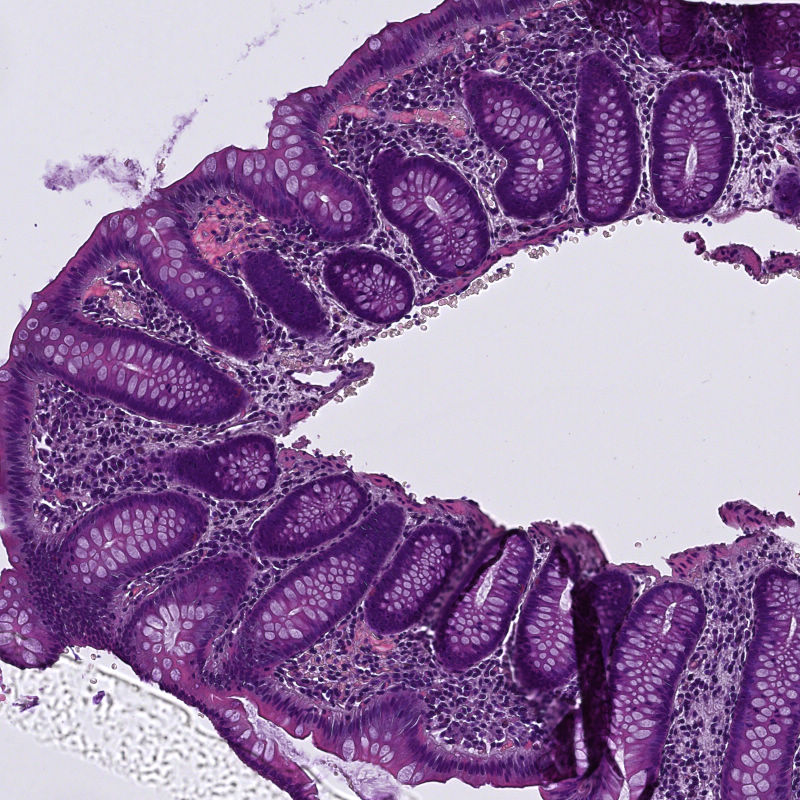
Colonic mucosa, H&E; the field is about 0.7 mm wide.
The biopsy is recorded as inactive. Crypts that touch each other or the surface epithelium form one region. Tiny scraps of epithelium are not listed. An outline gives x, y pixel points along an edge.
Epithelium:
445,0 428,13 389,23 326,84 280,101 264,149 229,146 209,154 139,206 106,216 33,297 0,368 1,537 10,566 0,575 0,659 43,671 68,649 109,651 141,680 204,715 243,763 292,799 321,799 306,772 255,727 245,702 292,737 309,737 317,748 375,766 408,787 457,779 477,789 537,787 543,799 652,799 678,684 707,620 704,598 692,585 666,579 626,616 634,591 628,576 614,568 582,582 580,544 559,540 520,614 517,674 534,692 561,687 599,632 604,695 594,709 566,714 545,748 475,755 432,737 413,694 330,710 274,676 279,663 312,646 362,599 402,531 405,516 394,504 380,506 349,537 281,580 222,654 214,652 215,640 252,574 236,554 220,554 174,578 123,625 118,606 136,577 199,540 208,524 199,503 172,492 130,494 64,532 48,530 37,518 31,427 44,380 59,379 176,426 213,425 238,415 248,402 236,382 188,349 89,320 83,298 97,278 117,266 136,267 213,347 245,361 256,357 261,339 254,310 204,257 196,240 198,213 213,198 236,194 269,218 305,221 328,241 364,236 373,220 367,196 323,148 333,119 437,44 559,0
474,76 465,85 468,109 483,141 507,161 496,186 502,207 521,220 546,216 564,201 571,182 567,136 555,115 518,83
593,56 579,73 576,198 583,217 605,226 627,213 637,192 642,138 622,78 605,58
584,0 603,10 627,13 641,44 654,56 664,59 680,57 696,44 702,19 702,8 698,3 684,0
704,75 677,78 654,108 651,184 659,206 680,220 701,216 717,202 735,157 726,100 719,84
752,6 745,18 744,33 752,63 753,92 774,110 794,111 799,108 799,4
250,252 243,259 242,272 260,300 301,336 312,339 323,336 329,321 314,293 277,255 268,251
328,258 324,280 337,300 354,315 385,326 411,311 416,295 413,281 389,258 356,249
379,156 372,165 379,206 407,236 421,265 448,281 475,276 492,258 489,220 472,186 428,156 405,159 395,150
788,171 776,184 773,198 780,211 793,217 799,213 799,176 794,171
279,477 276,443 263,434 241,435 204,448 157,452 149,458 152,468 170,479 232,501 263,496
367,490 349,474 312,480 260,522 253,545 265,555 285,558 333,539 358,520 370,501
456,532 444,525 425,525 413,533 367,601 365,618 371,629 390,635 420,621 462,565 463,548
522,529 499,530 475,556 441,610 435,650 445,668 459,671 474,665 506,636 535,560 534,546
776,566 760,575 753,593 754,637 732,714 721,799 792,796 799,741 799,575
Epithelium makes up about 60% of the tissue, in 15 regions, 5 cut by the border.